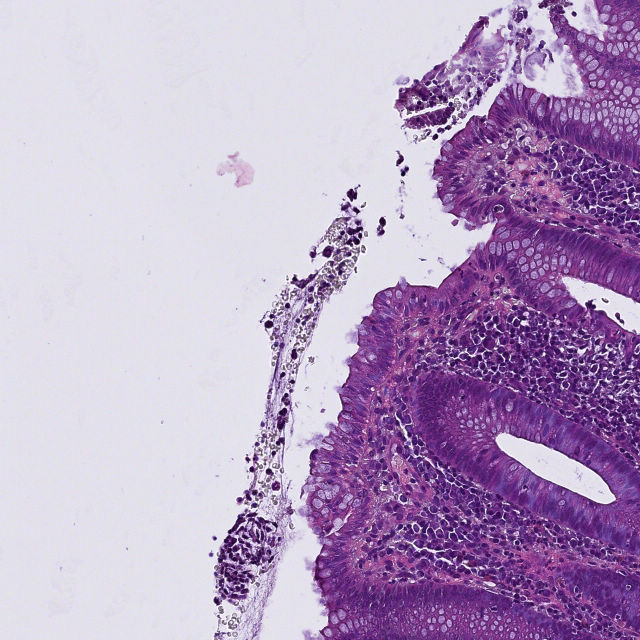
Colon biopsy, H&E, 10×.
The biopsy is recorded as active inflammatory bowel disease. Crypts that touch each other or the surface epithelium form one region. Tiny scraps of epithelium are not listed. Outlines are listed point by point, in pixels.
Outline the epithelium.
(639, 0) (593, 0) (601, 33) (572, 25) (555, 3) (553, 29) (577, 67) (583, 93) (546, 95) (514, 81) (485, 115) (442, 145) (433, 177) (445, 211) (492, 230) (439, 286) (403, 282) (378, 293) (359, 327) (337, 422) (311, 453) (304, 513) (321, 545) (313, 568) (327, 617) (320, 639) (602, 639) (478, 587) (389, 583) (362, 574) (356, 544) (374, 501) (350, 467) (364, 451) (372, 400) (393, 368) (400, 325) (453, 311) (492, 276) (501, 276) (529, 305) (639, 361) (639, 334) (586, 309) (563, 281) (597, 284) (639, 303) (639, 257) (535, 221) (503, 197) (486, 197) (477, 185) (487, 154) (514, 123) (639, 170)
(453, 110) (450, 107) (428, 112) (408, 119) (406, 123) (415, 129) (445, 124) (451, 117)
(481, 17) (472, 24) (468, 38) (457, 52) (456, 59) (460, 63) (474, 64) (479, 70) (489, 74) (496, 71) (502, 63) (506, 41) (500, 29) (497, 29) (490, 38) (485, 38) (483, 33) (490, 21) (486, 17)
(419, 382) (416, 426) (441, 459) (533, 514) (639, 557) (639, 472) (606, 442) (502, 387) (442, 372); excluding (496, 438) (506, 434) (564, 454) (597, 474) (609, 488) (613, 500) (599, 503) (538, 476) (506, 453)
(555, 565) (556, 577) (567, 591) (639, 634) (639, 576) (581, 563)
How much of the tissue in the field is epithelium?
About 45%.